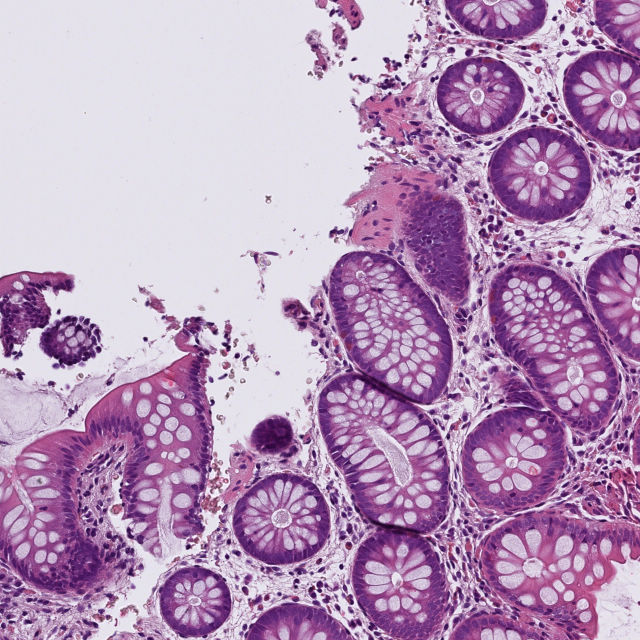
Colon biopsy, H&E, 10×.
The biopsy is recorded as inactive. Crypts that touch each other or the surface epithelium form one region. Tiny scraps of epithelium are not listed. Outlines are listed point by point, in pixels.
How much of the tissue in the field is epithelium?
About 55%.
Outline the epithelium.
490,57 459,61 446,70 437,86 437,104 443,116 455,127 477,137 508,126 525,99 518,75 505,63
444,0 463,29 490,40 527,37 543,25 548,13 547,0
533,126 512,135 494,153 488,180 510,212 531,222 549,223 583,205 592,187 593,171 573,138
595,0 597,25 631,55 584,55 569,68 563,95 574,120 593,139 632,151 639,148 639,0
353,251 332,270 329,300 362,372 341,375 321,392 318,420 354,503 377,528 352,568 359,605 389,635 429,639 450,595 425,536 449,510 451,466 421,407 446,388 454,346 436,305 399,262
409,187 397,198 399,228 408,253 430,286 461,302 471,288 465,210 448,193 429,186
619,247 592,265 586,289 598,320 617,348 639,361 639,247
199,322 176,336 178,360 109,393 82,429 47,434 12,466 0,466 0,555 29,584 60,596 81,594 113,575 80,527 76,505 80,472 111,445 126,451 121,499 129,537 158,556 166,503 174,535 198,541 214,440 210,354
0,277 1,338 8,351 22,344 31,330 46,326 40,346 48,356 68,366 93,356 97,340 91,327 71,316 48,325 52,310 44,292 58,295 71,291 74,284 69,275 21,271
529,263 511,265 494,278 488,312 498,344 543,400 518,378 499,373 497,385 511,406 484,420 461,455 468,493 500,512 537,504 555,488 568,459 558,418 574,429 597,430 621,389 616,363 574,288 555,271
277,473 241,497 233,512 233,530 249,555 285,566 319,553 332,522 327,502 313,482 302,475
286,419 272,417 258,425 251,437 252,444 257,451 265,455 275,455 288,447 293,441 294,431
639,526 584,521 550,511 530,513 501,526 483,544 489,585 508,603 553,629 539,632 500,616 478,615 466,620 450,639 596,639 598,592 616,575 618,565 639,562
184,567 175,572 159,591 160,611 167,624 179,635 186,638 204,637 216,631 229,618 233,607 231,592 224,579 214,571 201,566
247,639 353,639 321,607 286,603 264,613